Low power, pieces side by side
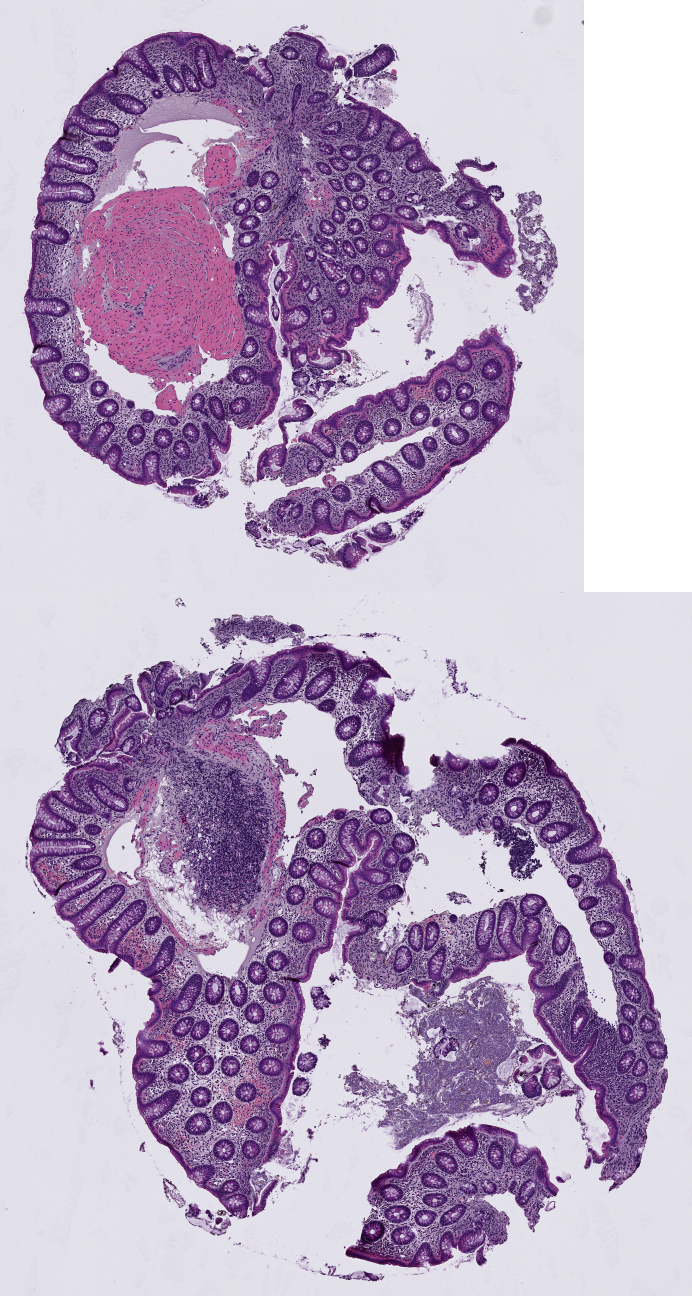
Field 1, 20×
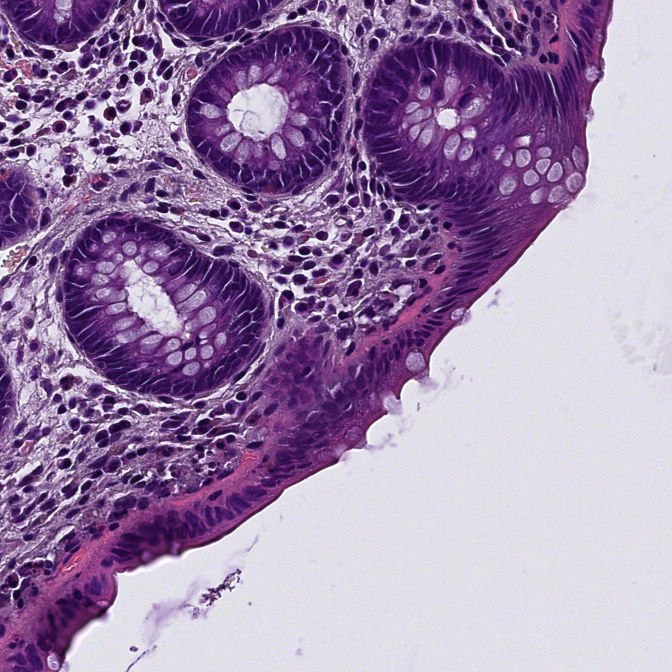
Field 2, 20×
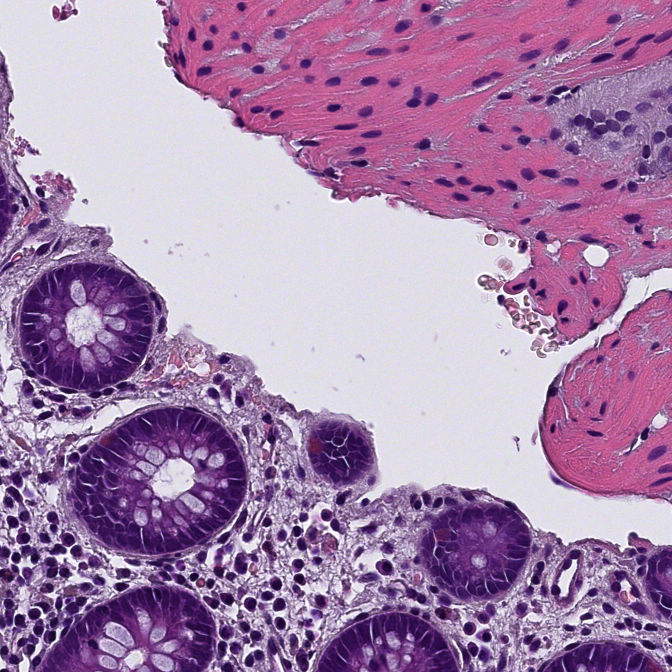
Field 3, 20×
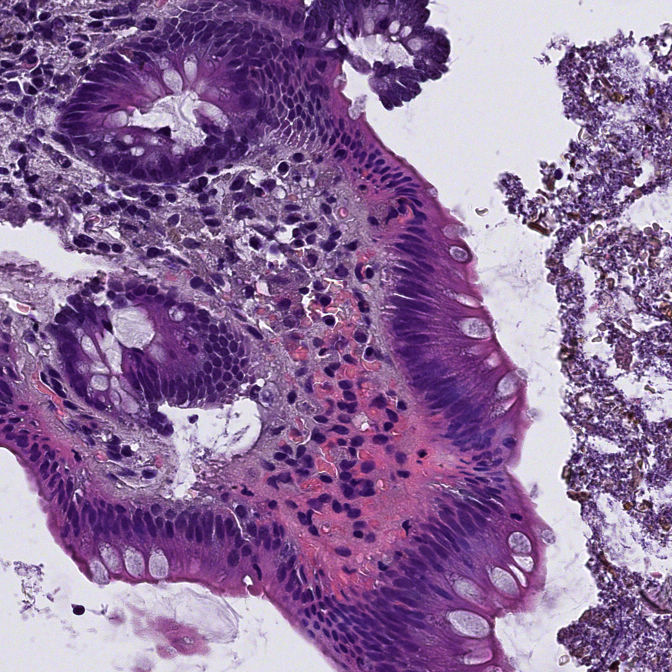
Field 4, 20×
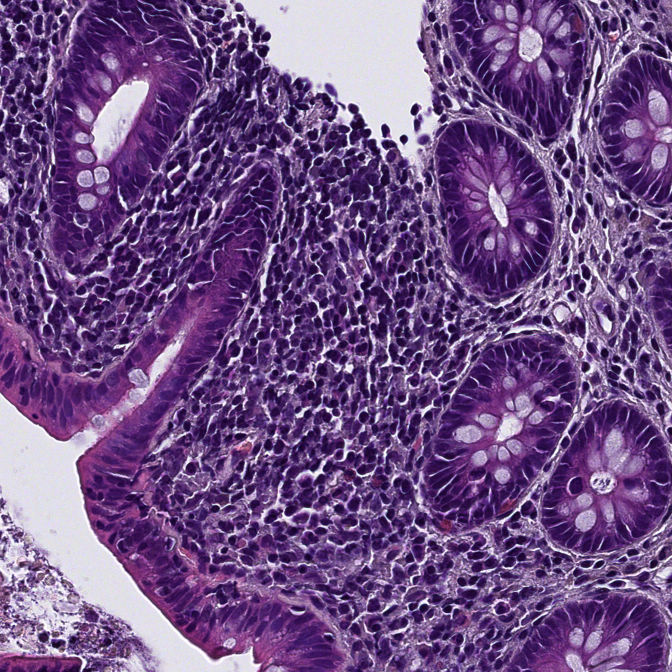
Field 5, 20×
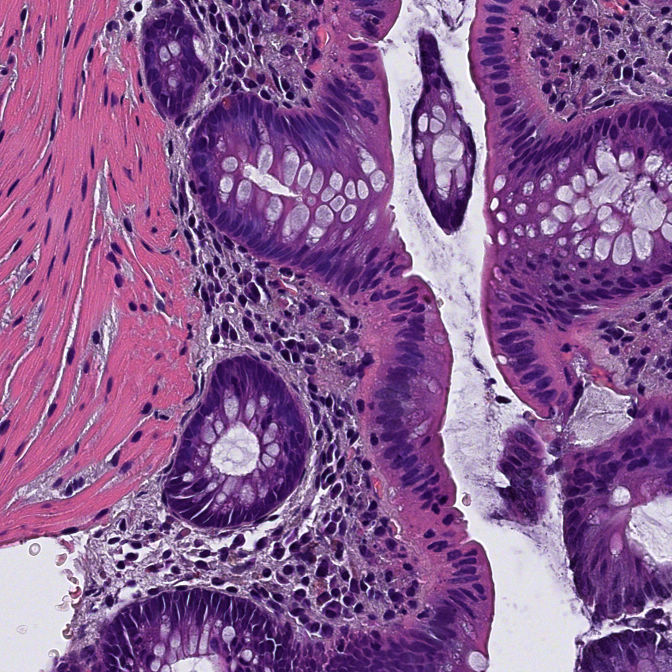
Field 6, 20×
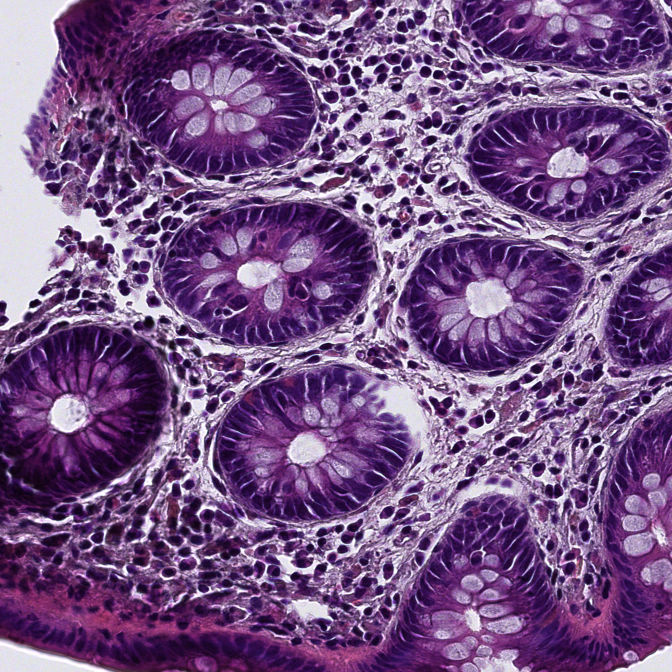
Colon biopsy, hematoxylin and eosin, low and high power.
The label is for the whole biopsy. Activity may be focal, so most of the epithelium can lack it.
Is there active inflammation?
Colonic mucosa without active inflammation.